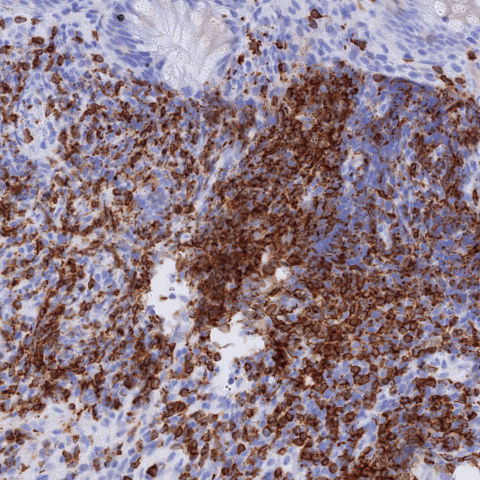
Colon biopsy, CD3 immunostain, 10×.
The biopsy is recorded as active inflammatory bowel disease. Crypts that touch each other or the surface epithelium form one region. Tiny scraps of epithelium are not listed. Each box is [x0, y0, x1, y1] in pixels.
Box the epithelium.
[0, 0, 71, 18]
[104, 0, 248, 104]
[374, 0, 479, 65]
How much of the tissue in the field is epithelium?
About 10%.